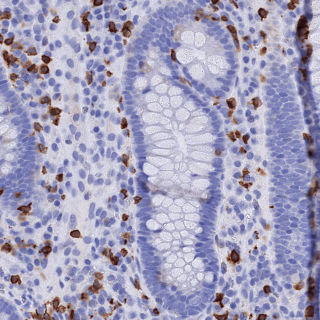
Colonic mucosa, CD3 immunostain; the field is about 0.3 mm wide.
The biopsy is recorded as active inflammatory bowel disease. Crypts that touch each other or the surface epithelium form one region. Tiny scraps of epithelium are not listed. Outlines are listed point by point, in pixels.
Epithelium makes up about 45% of the tissue, in 3 regions, 3 cut by the border.
Epithelium:
0,36 0,207 16,217 32,217 42,202 45,148 9,77
172,1 135,34 121,98 133,135 143,277 165,309 193,317 220,278 215,231 227,138 211,102 234,86 239,40 200,6
303,0 294,37 297,79 281,57 273,56 263,80 264,146 275,270 285,281 312,273 307,311 310,319 319,319 319,0